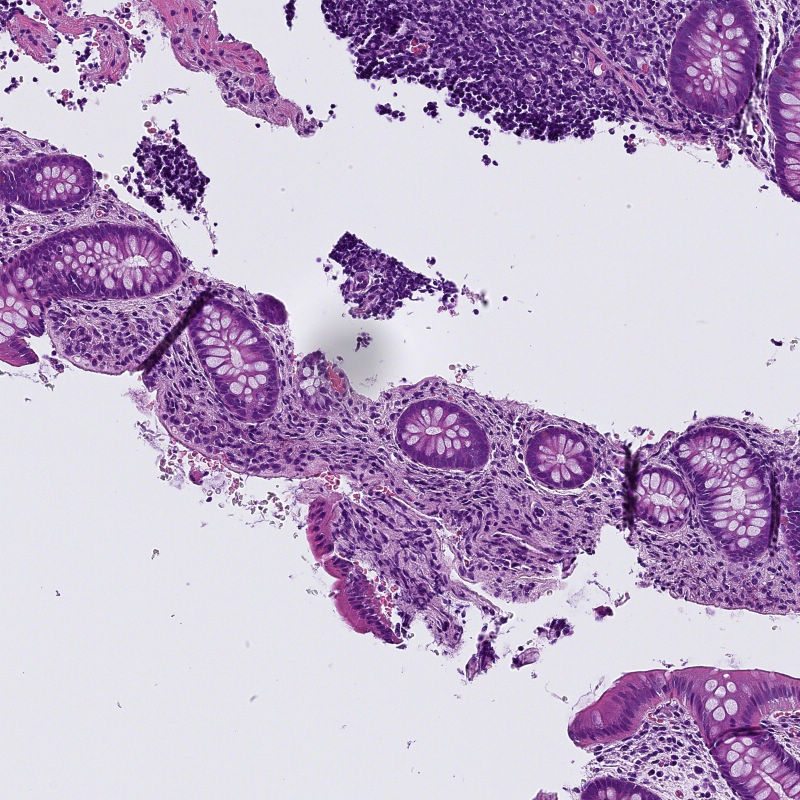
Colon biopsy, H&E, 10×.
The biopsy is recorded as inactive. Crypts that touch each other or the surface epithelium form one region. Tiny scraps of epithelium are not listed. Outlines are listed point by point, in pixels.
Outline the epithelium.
745,0 705,0 678,30 669,81 677,97 696,111 728,117 752,92 762,43
799,30 774,70 768,92 778,184 799,203
174,246 145,227 103,222 23,250 0,269 0,360 18,368 37,361 25,339 44,333 55,301 144,300 172,289 183,272
93,170 84,159 68,154 41,154 0,165 0,204 37,213 64,209 91,192
204,294 182,318 195,354 227,406 246,421 260,422 279,400 273,349 240,309
260,295 255,301 255,308 259,316 266,323 279,326 284,324 288,313 283,303 272,295
315,352 303,360 295,377 295,388 304,408 321,415 341,405 346,388 322,355
314,498 306,517 307,538 318,563 336,579 332,590 338,611 356,631 372,631 386,643 399,643 402,640 394,635 381,600 363,569 335,555 331,523 337,509 322,497
400,417 396,440 412,460 454,471 470,471 486,464 489,455 486,435 460,406 427,399 414,403
539,431 529,442 525,455 531,474 555,491 582,486 595,468 589,444 569,429 548,427
647,466 627,485 630,506 652,526 672,532 689,513 690,495 673,471 661,466
682,436 671,451 694,483 700,522 731,562 749,563 780,528 799,574 799,482 778,494 760,456 734,431 707,426
567,729 583,746 630,736 650,709 677,702 693,716 721,775 741,799 799,799 799,761 760,725 774,712 799,711 799,678 707,666 632,672 579,712
580,799 663,799 640,785 612,776 594,780
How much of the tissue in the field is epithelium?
About 30%.